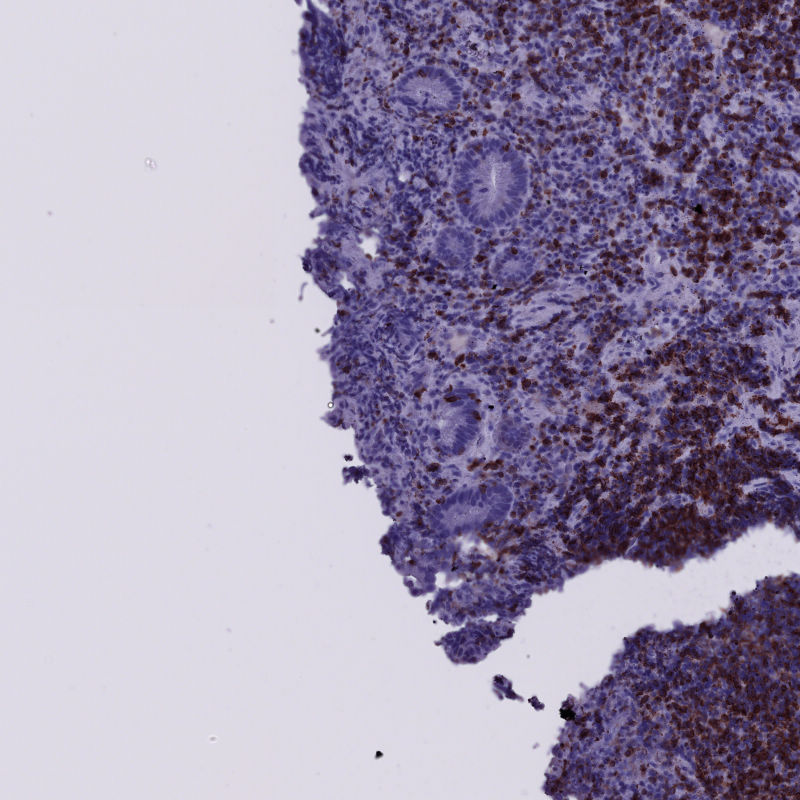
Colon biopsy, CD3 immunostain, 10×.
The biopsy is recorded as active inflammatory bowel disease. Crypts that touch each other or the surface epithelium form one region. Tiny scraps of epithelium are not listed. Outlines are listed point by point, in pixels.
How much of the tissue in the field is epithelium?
About 5%.
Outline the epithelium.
(399, 81) (399, 100) (408, 107) (428, 114) (451, 114) (461, 104) (462, 89) (443, 69) (434, 65) (420, 66) (406, 73)
(449, 227) (440, 233) (435, 242) (435, 252) (447, 266) (456, 269) (470, 262) (474, 255) (474, 241) (461, 228)
(484, 138) (468, 144) (459, 156) (452, 192) (467, 221) (480, 228) (497, 228) (522, 208) (528, 170) (510, 144)
(537, 257) (524, 248) (509, 246) (496, 258) (492, 270) (496, 282) (502, 287) (519, 287) (535, 274)
(512, 494) (496, 481) (474, 485) (436, 500) (427, 510) (425, 523) (440, 540) (485, 536) (506, 518)
(468, 385) (452, 388) (442, 397) (442, 431) (439, 439) (431, 445) (431, 452) (437, 459) (449, 460) (463, 455) (482, 430) (480, 399)
(507, 415) (494, 424) (491, 444) (497, 450) (513, 456) (524, 454) (529, 450) (532, 443) (531, 425) (523, 417)
(498, 634) (485, 624) (456, 631) (447, 637) (450, 653) (459, 662) (476, 662) (485, 658) (498, 645)